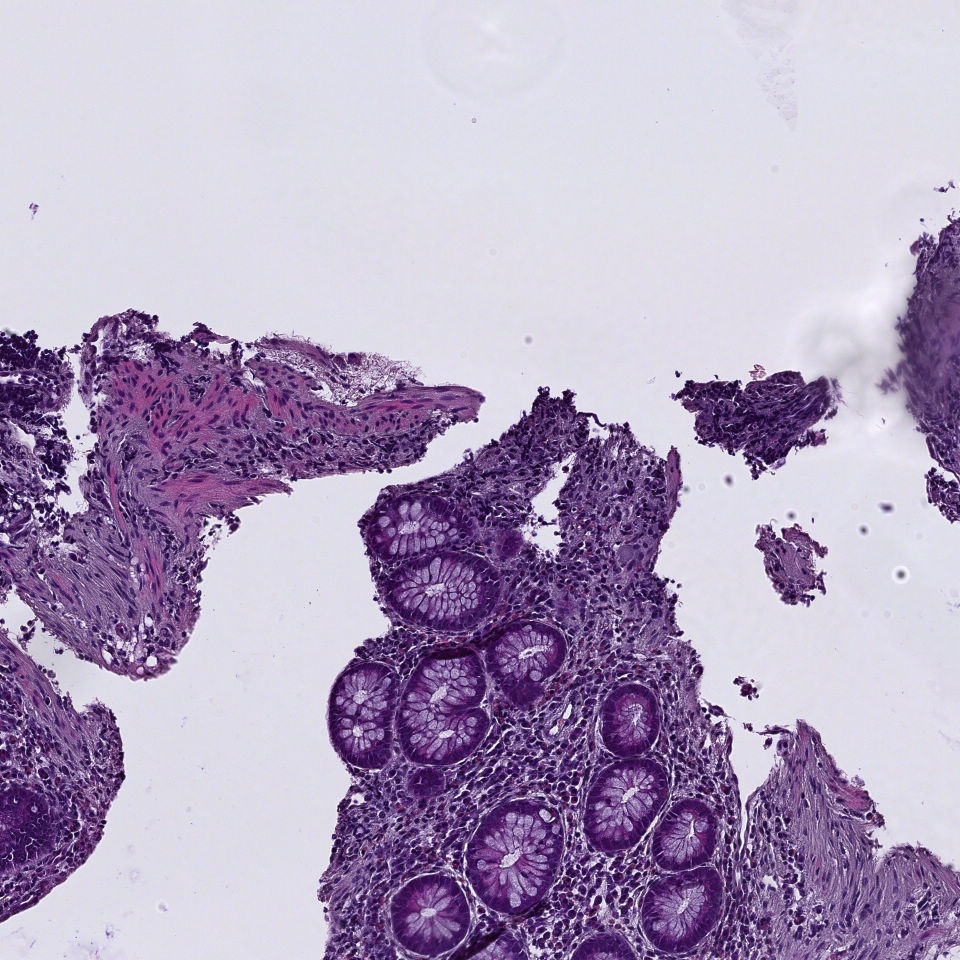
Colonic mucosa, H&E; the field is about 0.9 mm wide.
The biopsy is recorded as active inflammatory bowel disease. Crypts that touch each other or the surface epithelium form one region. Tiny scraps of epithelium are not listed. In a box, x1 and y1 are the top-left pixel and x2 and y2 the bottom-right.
Epithelium:
x1=367 y1=493 x2=504 y2=632
x1=486 y1=619 x2=567 y2=707
x1=494 y1=529 x2=523 y2=562
x1=328 y1=646 x2=490 y2=770
x1=583 y1=685 x2=670 y2=852
x1=0 y1=786 x2=56 y2=878
x1=391 y1=874 x2=471 y2=956
x1=408 y1=769 x2=444 y2=798
x1=466 y1=800 x2=565 y2=917
x1=640 y1=799 x2=724 y2=954
x1=452 y1=927 x2=528 y2=959
x1=571 y1=934 x2=637 y2=959
Epithelium makes up about 20% of the tissue, in 12 regions, 3 cut by the border.